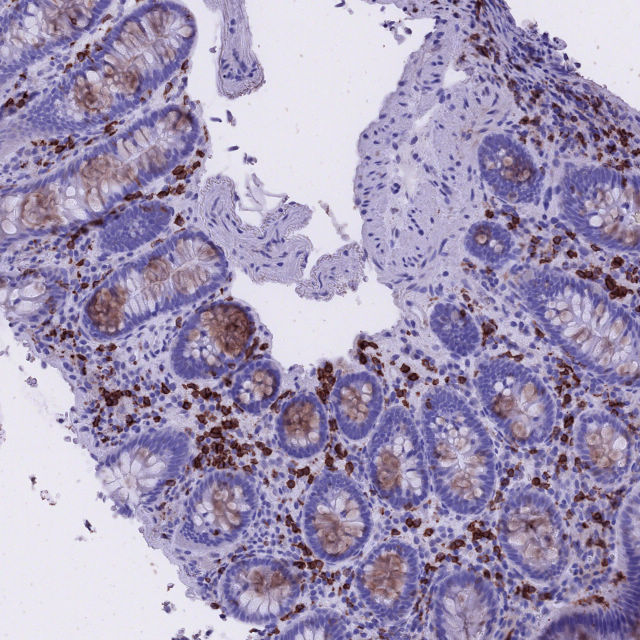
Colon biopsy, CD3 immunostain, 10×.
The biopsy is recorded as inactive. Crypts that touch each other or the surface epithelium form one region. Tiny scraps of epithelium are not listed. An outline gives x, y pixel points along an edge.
Epithelium:
(197, 117) (184, 105) (169, 105) (52, 174) (24, 185) (0, 180) (0, 254) (29, 238) (95, 222) (168, 174) (195, 149) (201, 136)
(195, 17) (170, 0) (136, 9) (30, 110) (13, 119) (0, 112) (0, 157) (28, 141) (85, 131) (136, 109) (187, 62) (198, 38)
(114, 0) (21, 0) (0, 20) (0, 103) (19, 74) (85, 37)
(225, 253) (200, 230) (179, 231) (114, 272) (88, 299) (83, 322) (93, 338) (111, 341) (195, 303) (226, 281)
(173, 207) (158, 199) (138, 202) (108, 224) (100, 235) (102, 247) (109, 252) (122, 253) (152, 241) (170, 222)
(473, 225) (465, 238) (465, 246) (472, 256) (498, 269) (503, 269) (516, 258) (516, 244) (504, 227) (483, 221)
(489, 135) (477, 152) (483, 180) (502, 201) (521, 204) (535, 201) (541, 192) (543, 177) (532, 156) (502, 133)
(567, 167) (559, 197) (565, 229) (595, 245) (639, 253) (639, 176) (607, 166)
(67, 273) (51, 265) (24, 270) (3, 269) (0, 272) (0, 307) (8, 315) (21, 321) (40, 322) (53, 314) (69, 293)
(249, 310) (233, 301) (217, 301) (198, 309) (174, 343) (171, 364) (175, 373) (188, 381) (206, 380) (227, 371) (256, 336) (255, 319)
(267, 357) (254, 359) (244, 366) (231, 388) (230, 397) (236, 406) (250, 415) (267, 409) (276, 400) (282, 385) (280, 368)
(350, 372) (337, 381) (332, 392) (333, 417) (347, 438) (362, 439) (383, 408) (383, 394) (370, 374)
(437, 305) (430, 316) (430, 327) (434, 335) (449, 351) (460, 357) (467, 356) (477, 348) (480, 341) (478, 327) (461, 308) (453, 304)
(482, 362) (476, 385) (491, 419) (515, 444) (545, 443) (553, 432) (556, 412) (543, 383) (505, 355)
(522, 279) (528, 308) (565, 355) (608, 383) (639, 387) (639, 323) (591, 285) (550, 268)
(183, 431) (148, 430) (99, 463) (97, 475) (121, 516) (136, 518) (146, 527) (157, 522) (153, 506) (179, 478) (190, 454) (191, 440)
(255, 484) (234, 472) (214, 473) (201, 482) (188, 498) (177, 543) (196, 551) (221, 549) (233, 543) (259, 507)
(301, 394) (282, 407) (276, 432) (278, 444) (287, 455) (307, 459) (319, 453) (329, 440) (329, 425) (318, 398)
(327, 473) (309, 494) (303, 526) (310, 547) (321, 558) (340, 562) (365, 547) (373, 516) (362, 491) (348, 476)
(387, 410) (367, 455) (379, 495) (397, 509) (421, 504) (429, 493) (429, 465) (435, 491) (446, 506) (461, 515) (482, 511) (494, 491) (496, 456) (489, 431) (466, 400) (435, 389) (422, 401) (427, 461) (409, 412)
(518, 491) (509, 497) (498, 523) (501, 547) (528, 577) (550, 581) (561, 575) (570, 561) (563, 517) (542, 494)
(639, 490) (619, 519) (620, 571) (613, 596) (600, 607) (565, 611) (535, 639) (639, 639)
(596, 411) (579, 420) (575, 447) (583, 468) (600, 484) (610, 485) (629, 470) (633, 437) (610, 414)
(225, 574) (221, 586) (225, 613) (245, 624) (262, 625) (293, 613) (301, 594) (299, 578) (288, 565) (272, 557) (242, 560)
(351, 639) (343, 618) (333, 609) (313, 612) (298, 618) (278, 637) (278, 639)
(390, 541) (376, 547) (360, 565) (356, 585) (370, 610) (385, 620) (398, 621) (417, 594) (419, 560) (407, 543)
(451, 575) (437, 589) (434, 599) (436, 638) (492, 639) (499, 615) (499, 600) (493, 587) (472, 571)
Epithelium makes up about 40% of the tissue, in 27 regions, 9 cut by the border.